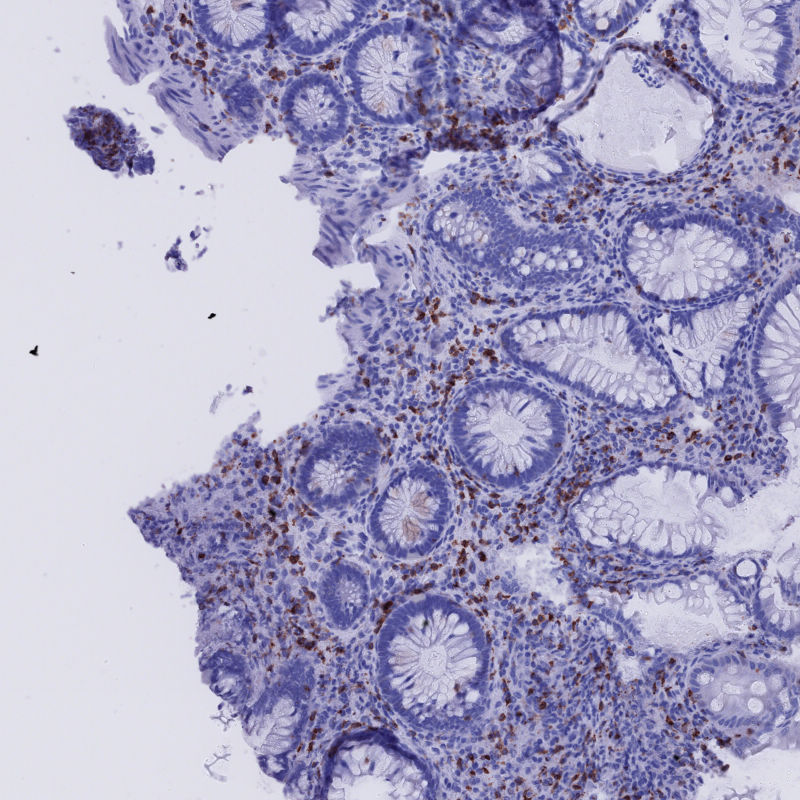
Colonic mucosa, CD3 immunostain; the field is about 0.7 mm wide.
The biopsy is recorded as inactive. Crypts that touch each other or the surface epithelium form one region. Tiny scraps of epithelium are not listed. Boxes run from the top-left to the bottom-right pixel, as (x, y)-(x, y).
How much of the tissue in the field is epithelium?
About 40%.
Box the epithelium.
(191, 0)-(381, 56)
(220, 74)-(263, 124)
(281, 74)-(348, 144)
(344, 19)-(438, 125)
(444, 0)-(656, 115)
(681, 0)-(799, 99)
(132, 152)-(156, 176)
(425, 186)-(590, 289)
(500, 203)-(759, 418)
(504, 143)-(575, 197)
(450, 379)-(567, 488)
(750, 265)-(799, 446)
(297, 422)-(383, 509)
(369, 465)-(452, 559)
(566, 458)-(799, 679)
(319, 563)-(369, 629)
(377, 595)-(492, 732)
(201, 644)-(316, 783)
(316, 727)-(441, 799)
(686, 651)-(799, 761)